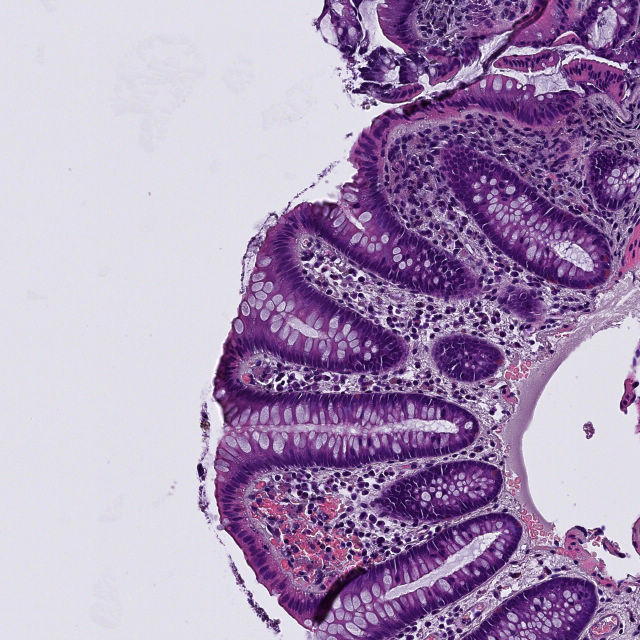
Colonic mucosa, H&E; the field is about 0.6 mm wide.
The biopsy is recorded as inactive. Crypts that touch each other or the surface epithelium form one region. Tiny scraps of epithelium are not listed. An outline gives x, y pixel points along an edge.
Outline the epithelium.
(639, 0) (593, 0) (581, 14) (578, 0) (532, 0) (531, 13) (485, 58) (482, 45) (493, 33) (486, 0) (466, 0) (464, 38) (449, 47) (430, 46) (418, 34) (422, 0) (324, 1) (322, 14) (351, 48) (363, 35) (360, 7) (377, 3) (392, 45) (374, 50) (361, 76) (366, 90) (394, 106) (359, 136) (349, 158) (356, 171) (336, 201) (300, 204) (266, 232) (213, 391) (223, 416) (214, 461) (221, 526) (258, 582) (318, 639) (387, 639) (454, 604) (508, 564) (523, 529) (506, 512) (479, 515) (382, 564) (355, 568) (325, 592) (290, 577) (248, 512) (247, 493) (259, 478) (286, 469) (352, 470) (443, 457) (469, 447) (480, 431) (470, 411) (433, 395) (270, 392) (249, 384) (246, 367) (259, 356) (355, 374) (384, 373) (407, 358) (400, 337) (313, 286) (300, 262) (301, 240) (320, 237) (411, 292) (449, 301) (476, 295) (481, 281) (463, 262) (409, 231) (393, 213) (383, 183) (392, 136) (399, 128) (467, 111) (547, 128) (593, 96) (627, 103) (635, 89) (627, 72) (592, 59) (568, 61) (553, 48) (576, 44) (613, 62) (639, 59) (639, 40) (621, 45) (636, 25); excluding (484, 59) (482, 73) (470, 81) (462, 80) (454, 87) (450, 89) (443, 90) (440, 92) (436, 92) (429, 98) (420, 99) (413, 103) (410, 102) (411, 99) (422, 93) (427, 86) (433, 87) (438, 84) (446, 84) (453, 82) (464, 68) (470, 67) (473, 63) (482, 58)
(442, 152) (440, 168) (454, 195) (507, 256) (528, 271) (572, 290) (589, 290) (608, 280) (613, 271) (611, 249) (596, 227) (555, 206) (505, 165) (467, 146) (452, 144)
(594, 151) (587, 161) (587, 178) (597, 203) (613, 211) (625, 208) (639, 189) (639, 160) (608, 149)
(433, 346) (431, 357) (435, 367) (455, 382) (470, 384) (496, 374) (504, 361) (498, 347) (465, 334) (440, 338)
(502, 294) (502, 304) (522, 320) (536, 324) (543, 318) (545, 308) (535, 291) (510, 287)
(504, 478) (498, 468) (479, 460) (443, 463) (392, 483) (375, 507) (382, 516) (404, 522) (448, 521) (496, 501)
(596, 588) (581, 577) (554, 577) (505, 601) (463, 639) (578, 639) (596, 611)
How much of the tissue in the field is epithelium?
About 55%.